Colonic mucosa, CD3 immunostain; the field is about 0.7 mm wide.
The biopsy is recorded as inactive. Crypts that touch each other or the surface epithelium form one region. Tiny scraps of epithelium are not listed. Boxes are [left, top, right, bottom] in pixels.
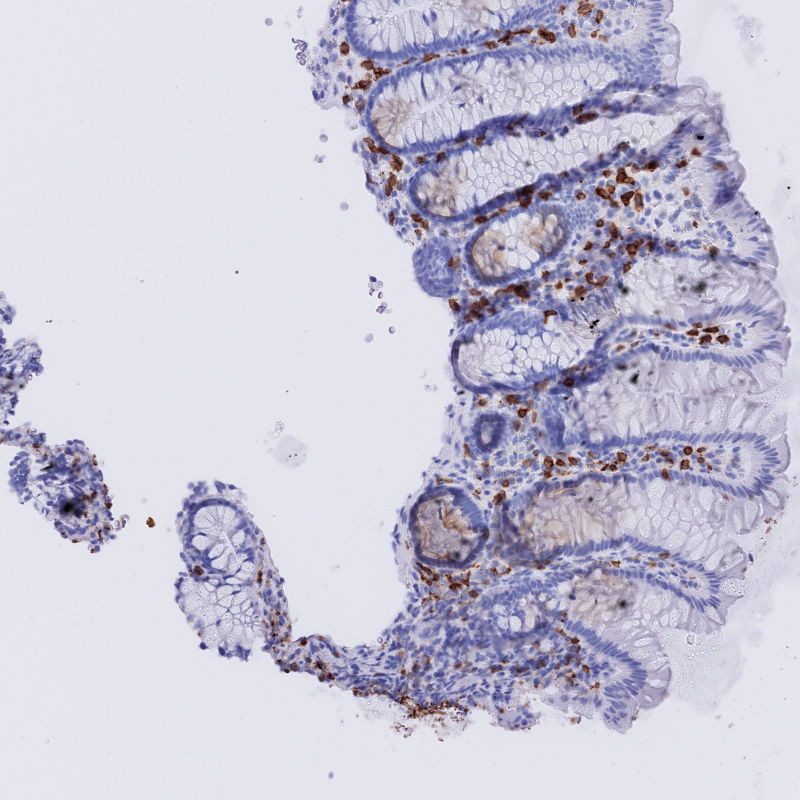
Epithelium makes up about 60% of the tissue, in 6 regions, 2 cut by the border.
Epithelium:
[344, 0, 791, 730]
[412, 237, 461, 298]
[0, 291, 15, 352]
[175, 497, 271, 662]
[408, 485, 489, 569]
[466, 411, 508, 455]